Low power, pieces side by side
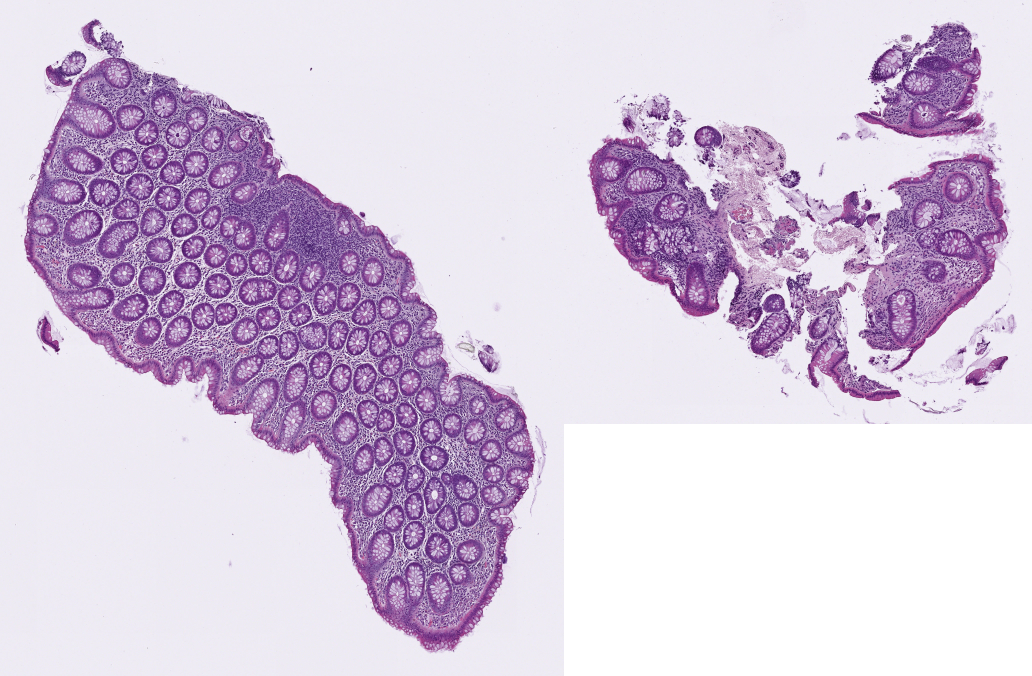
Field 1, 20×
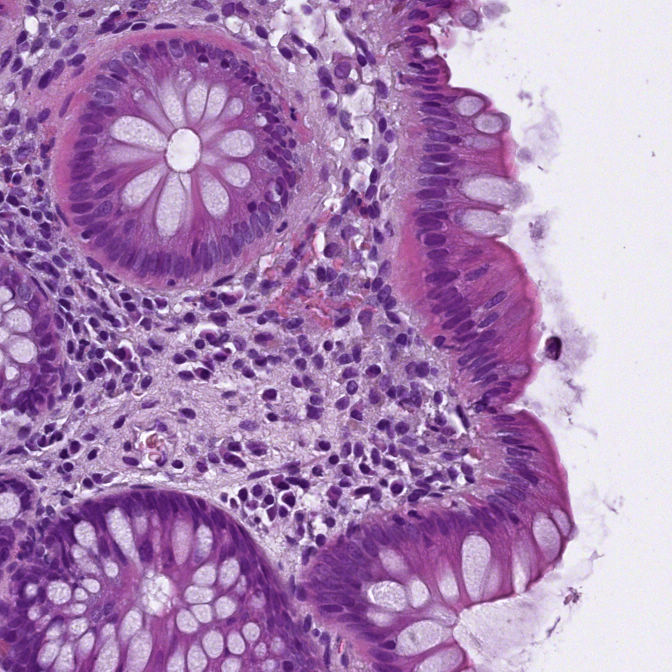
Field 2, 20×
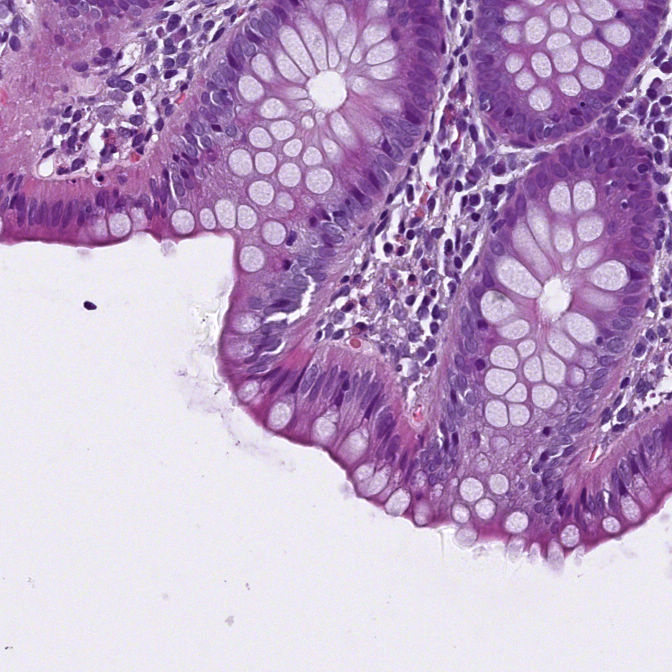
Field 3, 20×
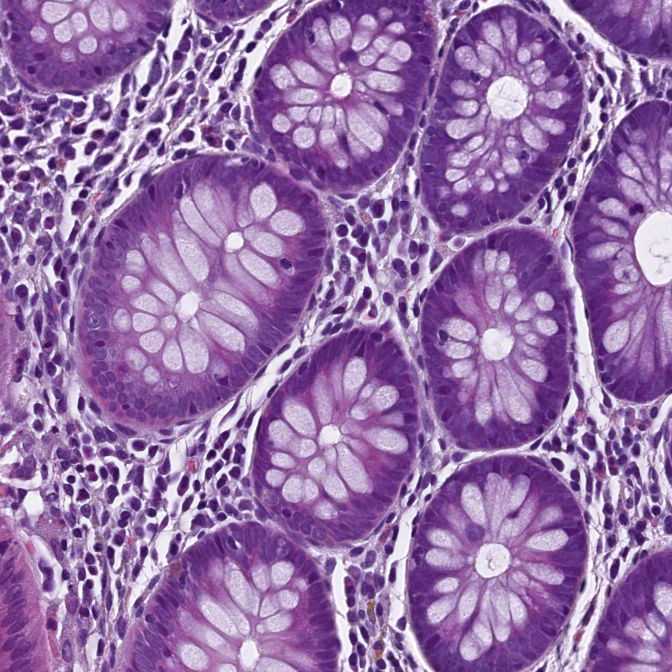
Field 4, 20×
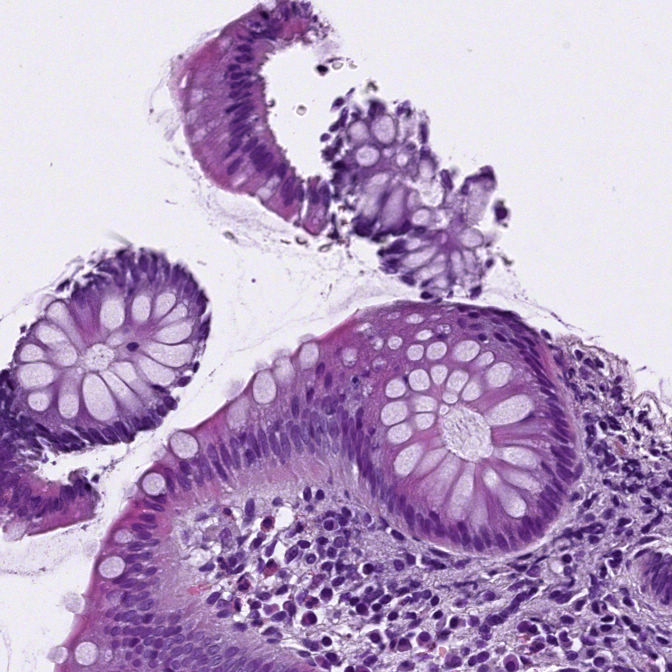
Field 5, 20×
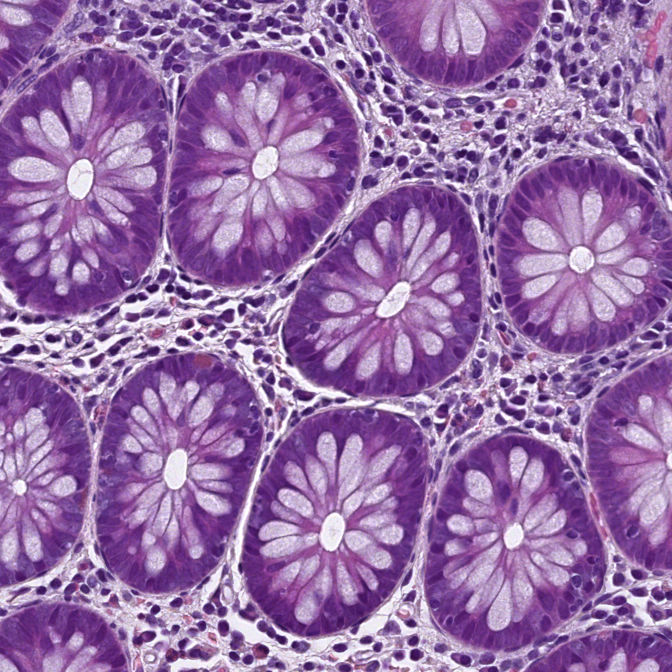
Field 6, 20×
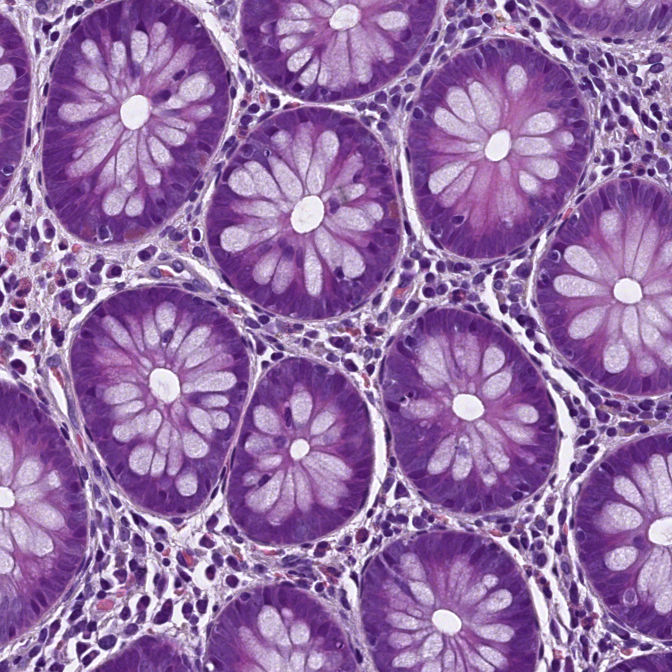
Endoscopic colon biopsy, H&E.
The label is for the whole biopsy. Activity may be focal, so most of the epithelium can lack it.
Inactive: the epithelium is free of neutrophils.